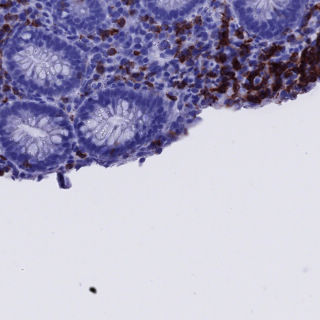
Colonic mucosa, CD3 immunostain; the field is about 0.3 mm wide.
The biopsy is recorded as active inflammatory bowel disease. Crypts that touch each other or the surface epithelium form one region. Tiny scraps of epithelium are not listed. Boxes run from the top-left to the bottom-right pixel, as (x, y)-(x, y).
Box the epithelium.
(0, 102)-(72, 172)
(5, 26)-(84, 96)
(55, 0)-(106, 33)
(76, 89)-(169, 159)
(143, 0)-(204, 20)
(233, 0)-(305, 39)
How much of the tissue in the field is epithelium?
About 40%.